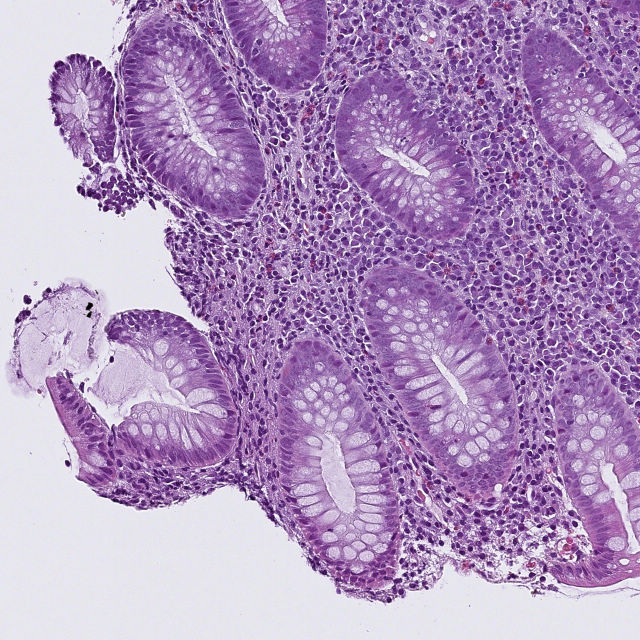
Colonic mucosa, H&E; the field is about 0.6 mm wide.
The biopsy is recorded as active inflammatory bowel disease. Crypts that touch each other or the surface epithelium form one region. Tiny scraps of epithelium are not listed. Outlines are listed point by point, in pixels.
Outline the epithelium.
(72, 54) (57, 63) (49, 81) (54, 122) (72, 143) (109, 159) (117, 138) (114, 81) (93, 57)
(155, 15) (121, 62) (130, 138) (166, 188) (220, 219) (240, 217) (266, 179) (241, 101) (206, 43)
(221, 0) (237, 48) (266, 82) (294, 93) (319, 74) (328, 31) (324, 0)
(362, 79) (345, 93) (338, 112) (341, 163) (412, 232) (440, 241) (458, 235) (476, 203) (468, 157) (400, 76) (387, 71); excluding (379, 149) (380, 148) (390, 149) (397, 154) (398, 153) (404, 154) (426, 169) (429, 172) (429, 175) (426, 177) (419, 174) (416, 174) (411, 167) (407, 168) (403, 166) (396, 159) (381, 153) (379, 151)
(539, 28) (522, 49) (534, 118) (639, 249) (639, 116) (562, 36); excluding (589, 123) (593, 123) (605, 128) (623, 148) (626, 155) (626, 158) (623, 162) (619, 163) (615, 161) (594, 140) (594, 135) (592, 131) (588, 129)
(182, 316) (159, 310) (118, 312) (110, 318) (106, 333) (114, 343) (149, 352) (182, 395) (205, 393) (191, 411) (144, 403) (110, 434) (70, 379) (59, 374) (47, 380) (54, 408) (78, 456) (78, 478) (97, 489) (114, 479) (117, 446) (152, 461) (192, 468) (213, 466) (231, 451) (238, 418) (228, 384) (204, 336)
(307, 339) (295, 347) (278, 387) (282, 494) (307, 540) (338, 575) (358, 588) (376, 587) (394, 578) (401, 551) (399, 500) (385, 441) (343, 361) (327, 345); excluding (326, 435) (333, 435) (339, 442) (345, 468) (355, 490) (354, 519) (362, 524) (360, 529) (346, 526) (342, 511) (330, 495) (325, 483) (317, 478) (321, 471) (318, 453) (323, 448)
(379, 269) (365, 285) (363, 308) (384, 375) (448, 477) (475, 498) (488, 496) (518, 452) (514, 393) (496, 347) (436, 283) (405, 266)
(583, 368) (565, 375) (552, 404) (565, 486) (592, 552) (581, 562) (555, 565) (551, 573) (561, 584) (596, 588) (639, 576) (639, 551) (632, 552) (621, 512) (602, 474) (602, 467) (610, 464) (626, 496) (627, 518) (639, 545) (639, 430) (606, 379) (596, 370)
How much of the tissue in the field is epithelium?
About 45%.